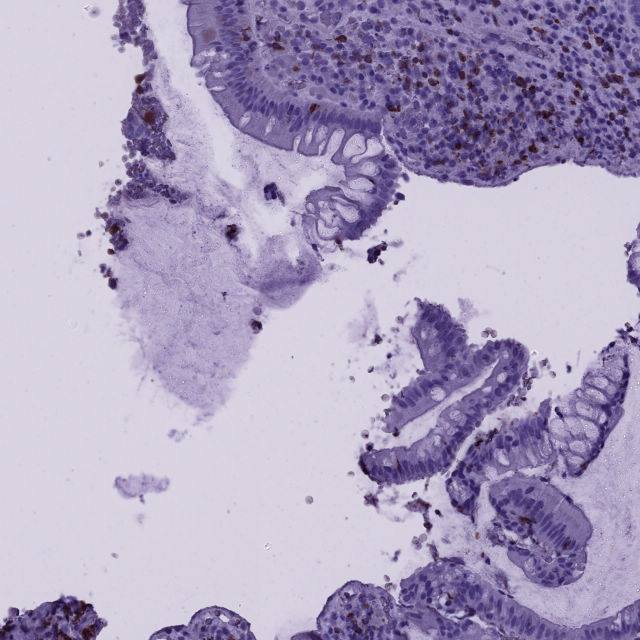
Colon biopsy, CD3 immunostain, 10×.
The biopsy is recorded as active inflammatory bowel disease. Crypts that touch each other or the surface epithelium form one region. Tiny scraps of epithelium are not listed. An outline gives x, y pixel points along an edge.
Epithelium makes up about 30% of the tissue, in 5 regions, 3 cut by the border.
Epithelium:
182,0 190,65 229,124 267,148 330,165 326,183 298,214 303,241 334,253 360,240 392,203 402,175 383,119 296,96 273,81 254,33 254,0
639,223 636,236 628,248 626,278 637,290 639,296
523,348 510,340 474,347 445,310 423,306 411,337 426,372 394,398 385,430 398,435 436,409 439,415 411,444 364,453 359,460 363,472 379,483 400,484 449,467 471,433 518,385 526,365
616,346 599,354 568,396 543,399 474,444 449,481 455,508 473,515 485,497 492,523 520,536 505,546 505,557 543,591 573,586 591,563 594,525 556,481 584,477 624,419 632,365
391,630 391,639 634,639 639,635 639,597 608,615 567,623 545,616 447,557 402,581 402,612